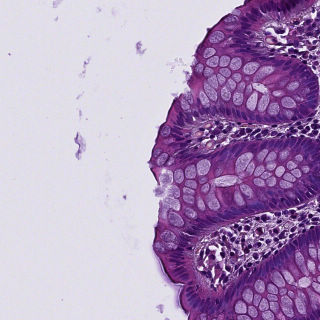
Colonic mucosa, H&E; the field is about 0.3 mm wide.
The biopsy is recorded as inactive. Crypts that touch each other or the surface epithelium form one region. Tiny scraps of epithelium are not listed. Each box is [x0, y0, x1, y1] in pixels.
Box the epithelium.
[150, 0, 319, 319]
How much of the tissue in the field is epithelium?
About 75%.